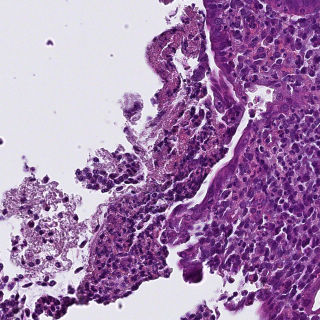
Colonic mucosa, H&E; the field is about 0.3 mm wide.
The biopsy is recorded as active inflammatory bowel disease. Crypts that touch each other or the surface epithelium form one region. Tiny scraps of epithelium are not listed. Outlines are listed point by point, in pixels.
Epithelium makes up about 15% of the tissue, in 5 regions, 4 cut by the border.
Epithelium:
223,0 202,1 206,10 211,50 218,68 209,77 210,88 214,96 214,107 226,123 224,142 226,144 230,142 243,116 245,107 250,108 253,104 249,101 246,93 248,91 254,92 259,87 267,86 273,89 272,100 266,103 266,109 261,113 259,119 248,121 233,149 231,159 214,176 202,202 193,207 187,204 179,204 165,220 162,239 168,245 176,246 190,240 194,224 202,220 211,211 216,203 219,190 230,175 241,166 241,153 257,135 279,115 286,114 290,109 303,109 313,98 310,92 276,78 263,77 258,80 243,80 238,76 234,65 235,47 226,20
265,0 282,12 297,15 309,12 319,4 319,0
205,238 201,238 197,243 190,245 179,253 179,265 183,270 183,277 186,282 195,284 203,278 203,263 212,253
224,303 227,310 238,312 244,307 249,307 257,302 261,319 303,319 302,314 297,310 296,303 291,298 265,288 251,292 239,301 227,300
319,276 302,295 300,302 306,312 312,316 319,314 319,306 317,308 314,307 315,299 319,291